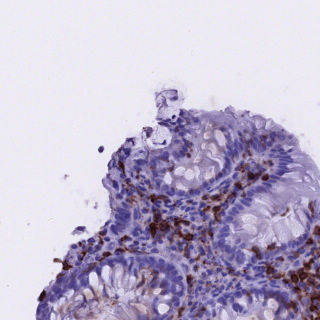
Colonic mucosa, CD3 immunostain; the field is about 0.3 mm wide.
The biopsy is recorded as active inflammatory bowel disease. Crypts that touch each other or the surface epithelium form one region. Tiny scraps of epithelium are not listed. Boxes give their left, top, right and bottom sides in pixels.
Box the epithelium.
left=141, top=107, right=319, bottom=265
left=36, top=255, right=182, bottom=319
left=182, top=286, right=297, bottom=319
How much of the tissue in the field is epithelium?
About 55%.